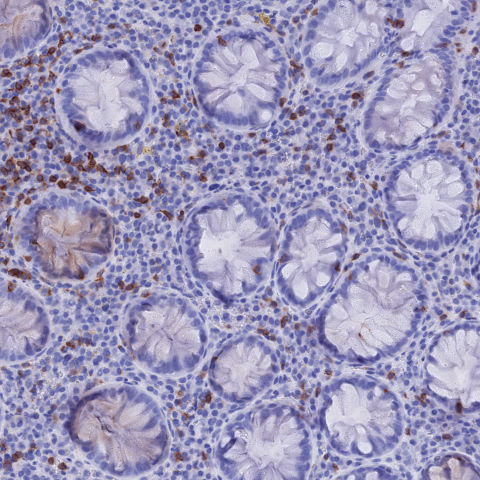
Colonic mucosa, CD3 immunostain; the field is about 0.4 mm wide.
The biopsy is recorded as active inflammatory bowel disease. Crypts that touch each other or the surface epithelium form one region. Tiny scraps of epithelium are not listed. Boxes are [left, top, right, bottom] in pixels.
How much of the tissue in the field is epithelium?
About 50%.
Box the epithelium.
[0, 0, 52, 61]
[60, 50, 151, 147]
[193, 31, 288, 128]
[303, 0, 479, 251]
[17, 194, 113, 280]
[184, 194, 278, 303]
[275, 208, 348, 307]
[315, 253, 428, 365]
[0, 279, 50, 363]
[125, 293, 207, 375]
[208, 336, 279, 404]
[318, 376, 404, 458]
[423, 323, 479, 415]
[65, 386, 169, 477]
[216, 404, 312, 479]
[337, 465, 402, 479]
[419, 453, 479, 479]